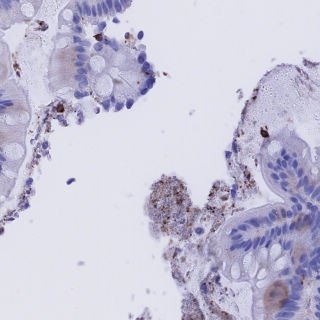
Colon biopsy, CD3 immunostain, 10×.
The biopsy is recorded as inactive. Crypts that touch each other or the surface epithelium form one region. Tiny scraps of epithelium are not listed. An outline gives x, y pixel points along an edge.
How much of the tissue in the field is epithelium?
About 50%.
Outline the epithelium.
(48, 0) (0, 0) (0, 209) (15, 189) (27, 159) (33, 115) (29, 93) (16, 77) (13, 54) (4, 37) (14, 25) (32, 24)
(69, 0) (58, 13) (48, 89) (88, 102) (95, 113) (130, 110) (155, 86) (155, 66) (136, 44) (101, 33) (90, 37) (88, 30) (123, 14) (133, 0)
(283, 128) (256, 155) (276, 199) (234, 217) (199, 254) (248, 289) (251, 319) (319, 319) (319, 141)